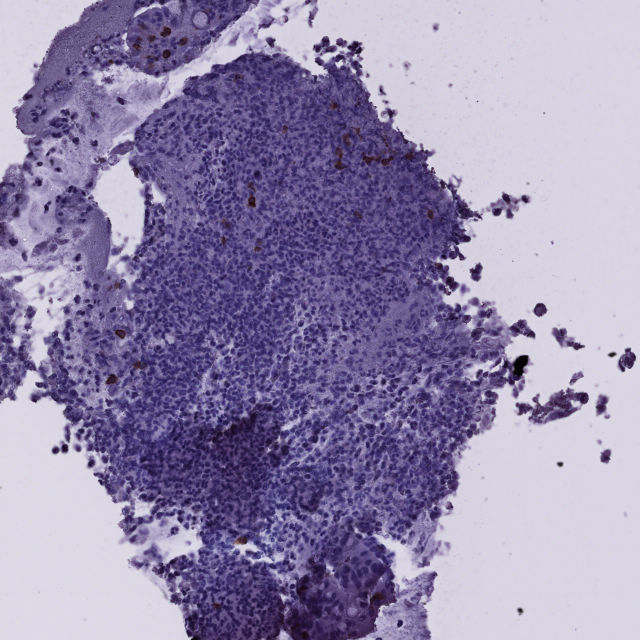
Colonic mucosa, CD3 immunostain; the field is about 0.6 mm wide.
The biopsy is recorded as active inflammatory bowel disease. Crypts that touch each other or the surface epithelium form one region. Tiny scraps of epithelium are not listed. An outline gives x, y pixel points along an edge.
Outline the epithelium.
126,45 134,54 158,38 196,46 226,20 221,12 202,4 167,1 149,7 128,25
389,547 351,531 330,542 297,583 293,606 282,621 290,639 354,639 366,634 380,607 396,592 389,573 393,561
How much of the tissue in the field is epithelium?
Under 5%.